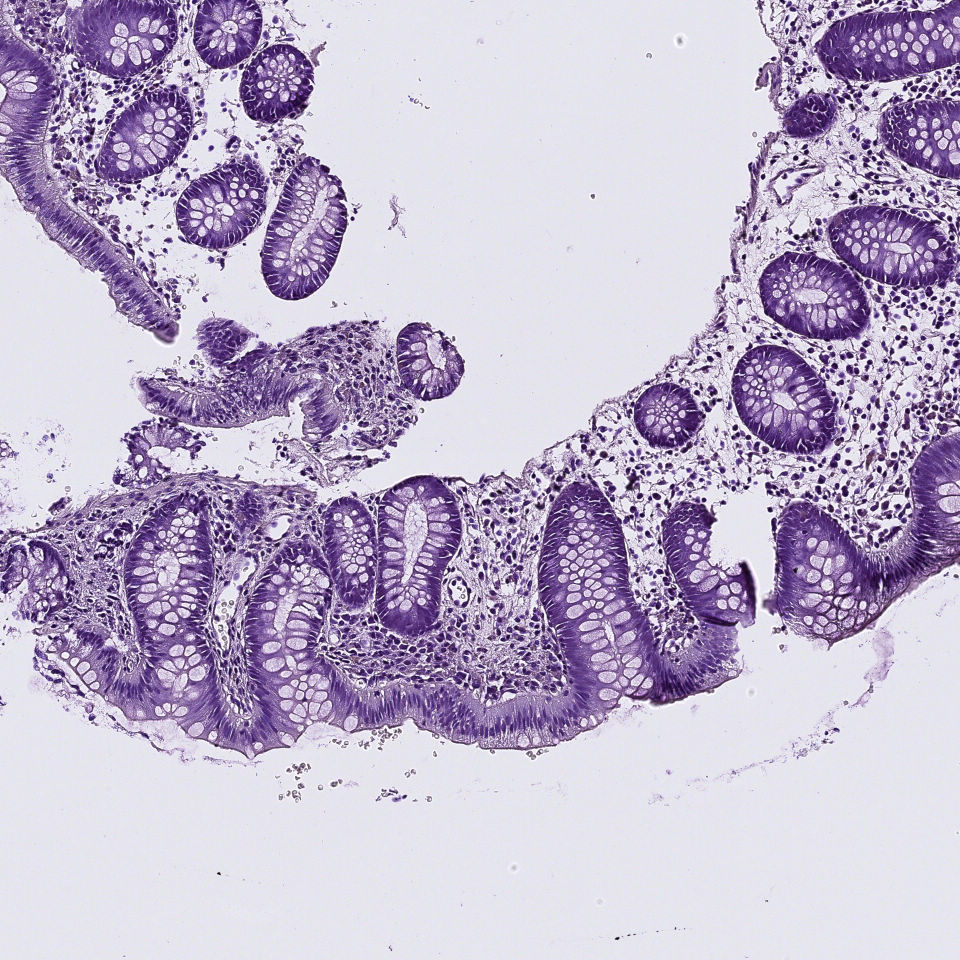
Colonic mucosa, H&E; the field is about 0.9 mm wide.
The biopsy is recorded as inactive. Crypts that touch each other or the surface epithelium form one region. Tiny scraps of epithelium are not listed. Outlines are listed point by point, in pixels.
Epithelium makes up about 50% of the tissue, in 20 regions, 7 cut by the border.
Epithelium:
0,0 0,84 5,90 0,106 1,173 47,235 102,274 120,311 159,340 169,342 178,330 163,304 127,265 123,253 58,190 44,157 57,92 55,77 32,49 11,35 3,21 4,0
74,18 81,58 113,78 131,77 157,65 173,50 179,36 175,12 158,1 94,0
185,96 170,88 157,89 127,108 111,128 97,158 99,174 108,181 127,184 171,166 186,147 194,126 191,104
206,0 194,24 194,46 201,59 213,68 234,67 257,47 264,22 262,10 255,0
289,44 265,50 243,74 240,98 254,120 274,123 298,113 309,99 313,68 306,56
826,94 808,94 783,114 783,123 789,135 806,140 831,128 838,110
959,0 934,10 859,12 825,33 818,57 835,75 860,82 901,80 959,63
883,114 878,130 892,155 912,167 959,181 959,101 908,103
253,159 233,159 194,181 182,194 176,220 188,241 223,250 243,241 259,224 268,188 262,168
314,158 301,161 291,173 261,251 265,282 286,301 304,299 326,282 349,222 340,180
764,270 759,280 764,311 784,328 830,342 857,339 867,327 871,311 864,290 832,261 788,252
828,226 839,257 880,283 910,289 946,281 956,266 954,249 933,222 903,210 853,207 837,214
329,385 316,378 300,381 288,378 278,354 264,343 238,358 249,338 248,331 230,320 208,319 198,327 197,337 211,365 224,373 222,385 212,394 190,395 153,377 138,376 135,379 140,391 138,400 158,415 159,421 154,417 144,420 119,439 129,452 128,467 117,468 112,479 130,491 150,490 163,482 166,468 157,457 147,454 149,449 162,446 173,451 180,447 188,450 193,460 205,446 199,439 201,434 186,425 242,429 272,417 289,417 289,404 296,398 300,400 306,439 321,445 331,439 340,423
411,323 399,334 396,342 396,357 402,384 422,401 442,399 457,388 465,371 465,362 457,348 443,334 440,336 439,350 444,364 437,365 429,349 429,342 434,336 433,330 426,323
665,382 650,387 636,402 633,425 650,445 673,449 697,433 702,415 686,388
748,351 732,377 734,404 747,428 792,455 816,455 829,447 838,410 819,375 787,347 762,345
757,597 743,561 725,568 710,561 714,519 706,507 681,503 662,523 663,546 700,632 682,655 665,658 633,592 621,521 601,490 575,482 549,511 538,564 539,599 568,661 563,698 491,706 450,685 358,689 320,651 333,593 356,609 374,600 390,630 423,634 438,617 444,573 462,541 454,494 434,476 417,475 386,492 377,523 359,501 335,500 323,516 325,553 306,541 289,543 260,576 243,623 253,703 247,718 229,705 205,639 215,566 209,504 200,495 168,500 127,554 123,582 143,653 137,671 121,668 118,650 97,627 72,623 51,646 85,686 129,719 175,719 191,737 244,756 284,747 310,723 343,729 349,720 364,731 411,719 456,743 530,750 589,731 622,697 661,706 727,681 736,626 756,619; excluding 418,504 425,513 427,531 418,558 413,562 409,562 405,559 407,546 405,544 403,523 410,505
253,490 248,490 242,494 231,510 231,538 233,540 238,539 243,533 254,528 266,515 267,506 263,497
959,432 928,447 915,462 911,521 887,552 866,553 837,521 808,502 790,506 776,537 777,584 766,602 768,611 837,642 875,625 900,597 959,558
32,541 10,550 2,568 0,588 11,595 26,584 26,592 13,615 18,620 42,623 66,604 72,577 63,559 50,545